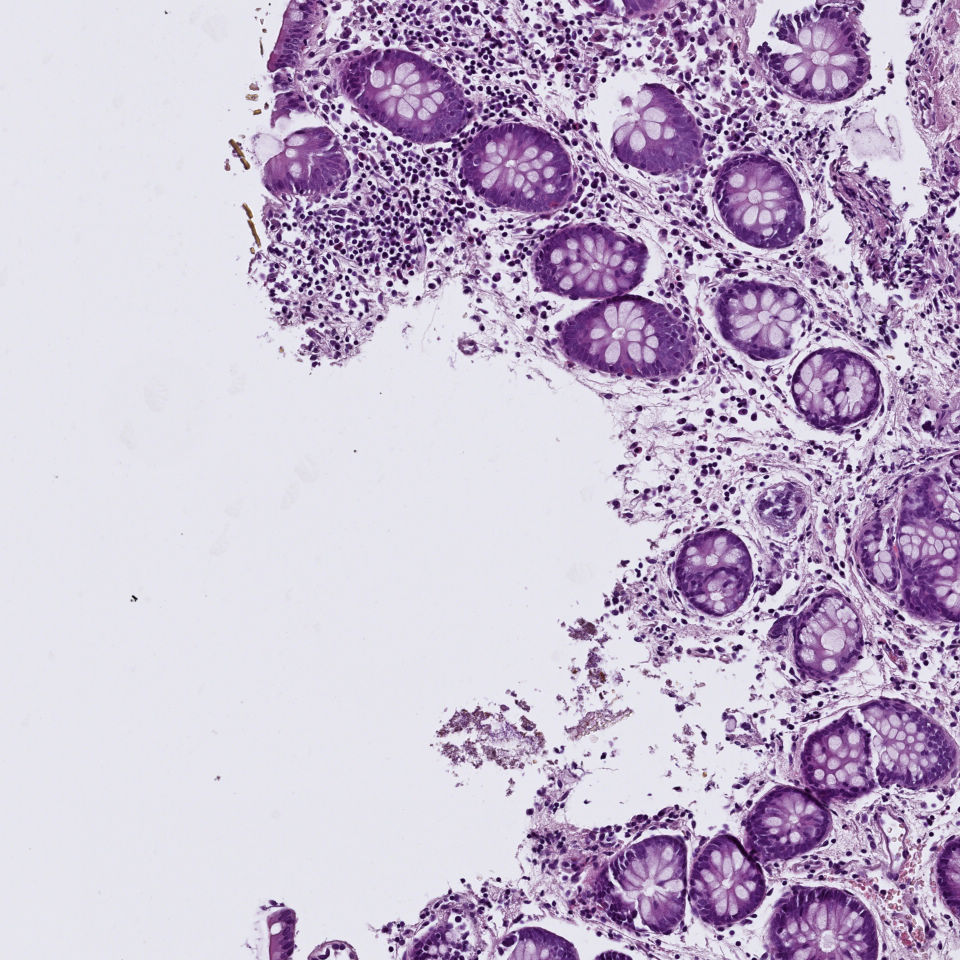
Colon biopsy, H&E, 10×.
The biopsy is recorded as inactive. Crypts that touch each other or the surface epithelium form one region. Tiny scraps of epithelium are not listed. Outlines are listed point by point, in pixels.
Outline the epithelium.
331,130 307,126 290,133 264,168 266,189 277,197 323,195 333,190 348,163
333,0 290,0 283,14 281,30 267,64 275,94 273,122 287,121 293,113 307,112 297,73 303,67 321,15
339,74 343,93 359,110 418,144 448,139 465,126 469,115 459,84 444,69 411,52 375,50 348,62
466,149 461,166 465,182 496,206 542,213 560,207 573,190 570,157 539,127 507,123 490,128
583,0 599,13 619,19 657,11 669,0
646,83 639,93 647,98 635,109 636,118 615,129 610,146 621,162 652,174 669,175 698,159 702,152 701,134 691,113 660,83
819,1 786,18 776,33 780,41 800,50 772,52 768,61 776,79 795,97 826,105 861,89 871,64 856,21 841,8
548,240 532,262 542,288 564,298 596,301 566,322 559,344 567,357 616,377 639,379 675,377 692,363 697,342 689,328 660,303 634,292 647,266 644,245 597,224 569,227
730,159 720,170 714,191 725,224 750,246 768,251 787,247 806,223 800,191 790,173 765,153
725,287 715,308 723,338 757,361 786,357 795,342 793,325 806,311 805,298 794,288 739,281
797,367 791,381 792,398 801,415 819,430 855,424 871,417 880,404 880,375 860,353 822,347
803,488 781,483 762,495 759,512 766,524 778,531 790,529 797,524 804,513 807,499
959,449 919,475 899,509 868,517 855,538 868,581 899,591 905,611 932,624 959,623
958,395 940,410 934,422 932,431 937,437 959,445
724,528 697,534 683,546 674,565 677,587 694,608 716,619 730,615 746,602 754,579 747,546 739,536
837,589 820,595 797,615 780,617 768,632 771,639 791,641 794,664 801,674 814,680 836,680 849,672 864,653 865,635 859,611 848,595
957,745 905,701 865,703 808,738 799,766 809,789 780,785 766,794 748,817 742,840 717,836 689,871 689,853 679,837 651,836 613,858 592,857 585,894 631,932 671,931 685,916 688,896 701,919 731,925 765,897 761,859 786,861 817,847 832,828 833,806 879,787 915,791 946,779 958,762
769,925 777,959 877,959 878,928 868,908 834,887 796,888
959,838 950,841 941,850 936,863 936,883 940,896 950,911 958,917
288,909 282,909 266,920 269,959 291,959 295,951 296,917
463,947 455,938 452,927 443,923 432,928 416,942 408,959 459,959
503,941 509,952 507,959 579,959 569,941 540,927 522,928
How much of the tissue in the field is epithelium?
About 30%.